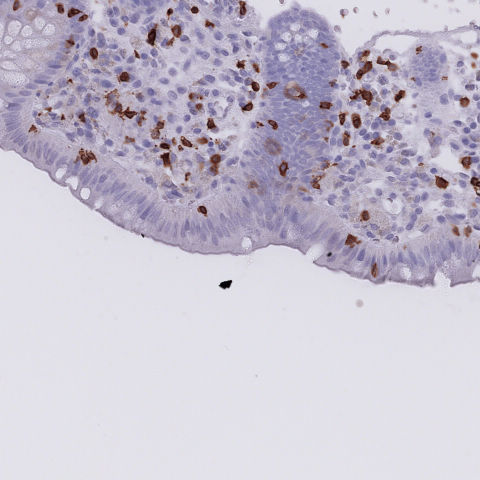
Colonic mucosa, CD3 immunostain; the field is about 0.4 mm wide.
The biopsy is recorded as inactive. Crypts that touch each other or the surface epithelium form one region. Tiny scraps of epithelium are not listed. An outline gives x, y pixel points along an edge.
Epithelium makes up about 45% of the tissue, in 3 regions, 2 cut by the border.
Epithelium:
0,0 0,149 45,173 115,227 190,255 317,249 318,267 374,286 435,287 438,276 451,287 479,284 479,236 435,226 399,245 374,245 315,202 330,165 346,56 322,14 292,7 269,20 261,44 262,104 249,125 241,172 213,202 188,209 164,202 128,168 43,131 33,120 42,90 64,72 84,38 90,0
120,0 124,8 135,14 147,14 156,11 172,0
424,40 411,48 408,78 415,90 431,95 448,83 450,65 448,56 440,45